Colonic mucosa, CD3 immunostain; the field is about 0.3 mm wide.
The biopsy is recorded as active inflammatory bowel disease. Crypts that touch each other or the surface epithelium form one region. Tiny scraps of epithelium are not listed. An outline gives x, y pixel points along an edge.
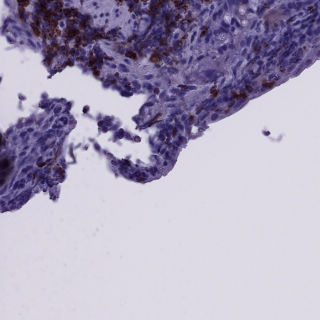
Epithelium:
(315, 0) (225, 0) (196, 43) (184, 74) (185, 84) (195, 87) (217, 81) (252, 33) (282, 27)
(319, 38) (297, 63) (290, 75) (291, 78) (294, 79) (299, 77) (304, 71) (311, 68) (319, 60)
Epithelium makes up about 10% of the tissue, in 2 regions, 2 cut by the border.